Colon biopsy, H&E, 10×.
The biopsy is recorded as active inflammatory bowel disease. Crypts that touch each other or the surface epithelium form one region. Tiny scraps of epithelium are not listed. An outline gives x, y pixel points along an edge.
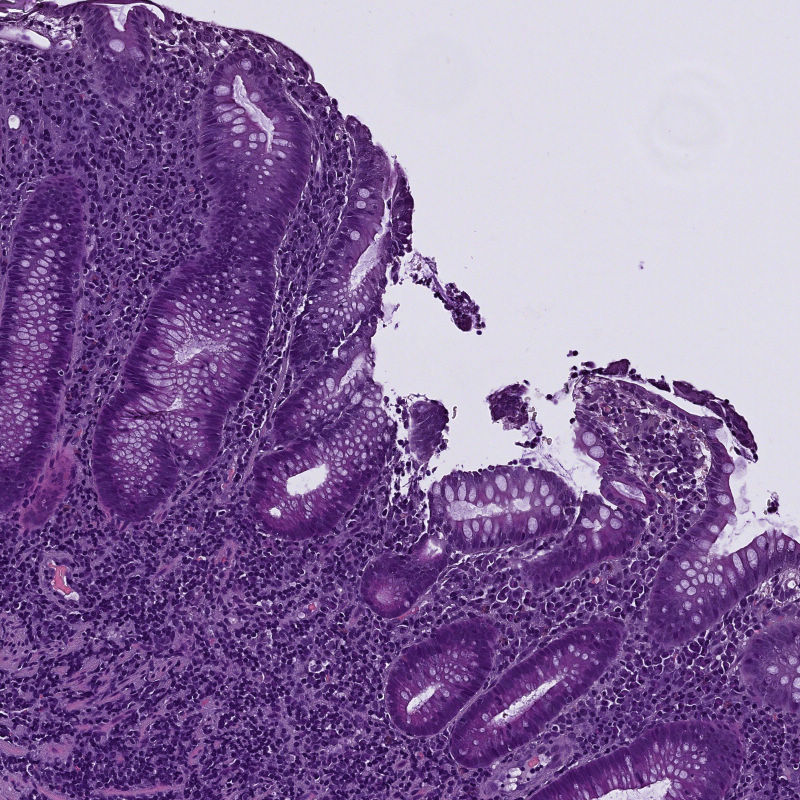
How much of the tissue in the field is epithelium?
About 40%.
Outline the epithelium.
39,2 33,13 82,24 96,79 109,98 125,100 137,92 150,60 150,32 158,24 154,12 139,5 124,13 94,0
251,49 218,65 200,105 199,159 214,194 208,245 150,304 94,436 99,498 125,521 155,512 181,473 215,459 223,422 260,367 274,257 307,180 310,135
351,115 344,121 355,142 355,183 289,346 295,373 318,367 275,414 273,435 288,447 254,467 248,504 264,531 296,541 341,520 397,439 372,375 372,339 412,231 413,198 403,171; excluding 325,467 325,478 314,489 309,489 304,493 290,493 288,481 291,478 321,466
71,174 45,179 23,208 0,324 0,511 31,497 27,519 35,526 51,516 67,483 62,468 41,474 55,446 85,251 83,197
618,379 617,385 639,399 694,423 710,452 705,511 666,557 654,583 648,625 656,640 670,646 691,639 770,578 785,581 783,597 799,596 799,542 783,532 767,531 734,552 715,552 736,512 730,483 736,465 719,432 726,425 756,460 757,447 746,421 728,400 697,391 685,381 673,381 674,394 707,408 712,416 691,415 638,384
654,494 588,398 575,411 575,445 598,465 598,493 580,498 557,475 537,467 499,465 453,472 434,482 426,494 426,533 405,554 375,561 362,577 361,598 379,616 396,618 415,605 454,553 497,550 564,534 560,545 522,571 538,591 559,586 589,566 632,549 655,508
437,402 417,402 413,406 410,440 412,448 422,460 433,455 448,424 448,412
514,384 499,392 494,392 487,399 494,420 504,417 505,422 513,423 514,427 519,429 528,420 527,405 521,401 524,387
492,620 446,626 402,655 386,688 396,727 417,737 435,734 475,695 493,664
618,626 591,621 511,669 457,723 450,740 456,760 486,767 532,741 606,670 622,640
785,621 748,643 741,667 748,684 765,701 799,713 799,623
743,749 733,733 705,722 660,724 530,799 720,799